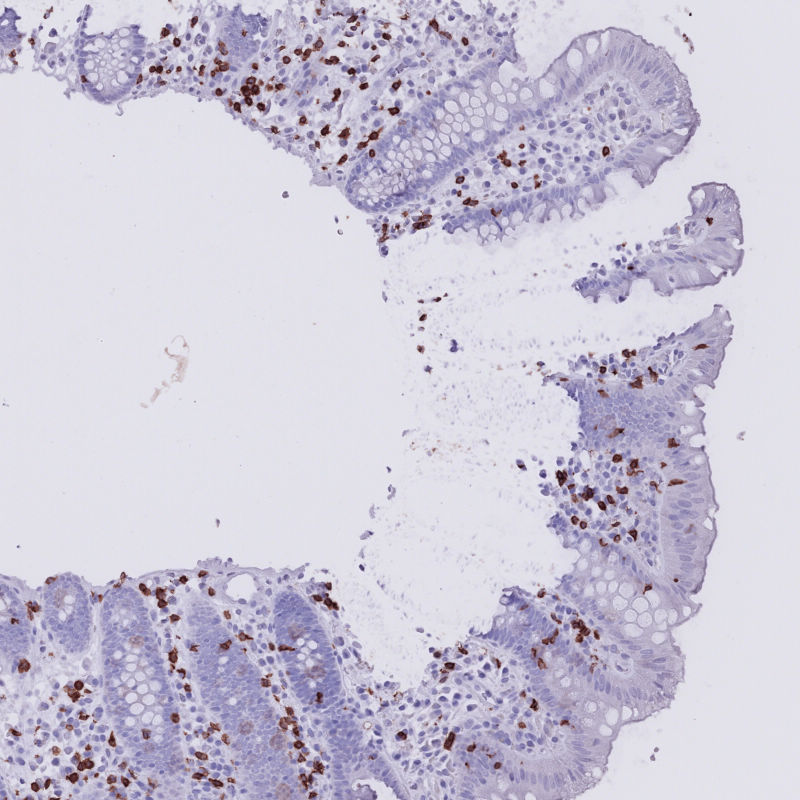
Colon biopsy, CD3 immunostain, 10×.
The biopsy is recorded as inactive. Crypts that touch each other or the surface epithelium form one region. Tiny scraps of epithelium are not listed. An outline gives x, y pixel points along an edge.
Epithelium:
4,5 0,14 0,45 5,48 16,48 22,44 27,33 21,30 17,24 22,17 15,7
87,3 79,11 73,33 76,70 92,100 110,106 128,97 143,81 149,40 138,23 88,33 94,8
268,16 246,13 240,7 228,12 220,24 217,36 217,50 220,55 236,65 252,58 260,49 261,39 267,36 271,29 271,19
701,115 688,79 671,56 622,27 579,34 540,76 506,82 504,66 518,71 524,61 516,40 510,40 400,119 352,166 343,192 365,214 392,213 424,198 512,134 568,106 603,75 626,80 639,94 645,115 638,137 614,160 572,183 467,208 442,227 450,236 473,235 485,247 515,235 520,226 545,226 554,217 574,220 600,208 616,190 615,175 627,174 648,187 687,149
737,193 718,181 694,185 688,193 690,213 687,216 707,228 708,234 701,244 650,257 639,266 631,265 606,275 586,275 574,282 574,291 596,303 605,295 615,303 624,303 640,281 649,282 657,293 671,296 677,291 704,289 729,275 734,277 745,257 744,222
723,303 684,333 686,359 663,386 583,379 567,385 586,447 633,449 664,470 663,573 654,574 631,550 580,528 562,512 549,519 563,549 577,554 559,579 562,594 629,654 634,671 622,676 590,659 515,586 507,588 488,629 474,627 470,635 500,649 526,674 564,744 551,756 521,756 488,733 464,736 453,759 455,799 575,799 598,785 624,727 675,700 684,670 674,633 690,620 719,535 710,456 693,438 707,435 699,391 714,387 735,325
0,578 0,659 16,665 27,659 32,646 32,616 18,592
50,576 39,590 42,623 71,655 89,648 98,625 103,702 115,734 162,799 182,799 189,768 181,710 150,605 135,587 117,583 95,612 79,576
191,604 184,641 188,665 239,770 240,789 247,799 308,799 261,669 214,605
282,590 271,610 276,649 295,699 324,739 330,799 378,799 372,781 396,799 412,799 350,703 323,616 296,590
Epithelium makes up about 50% of the tissue, in 10 regions, 6 cut by the border.